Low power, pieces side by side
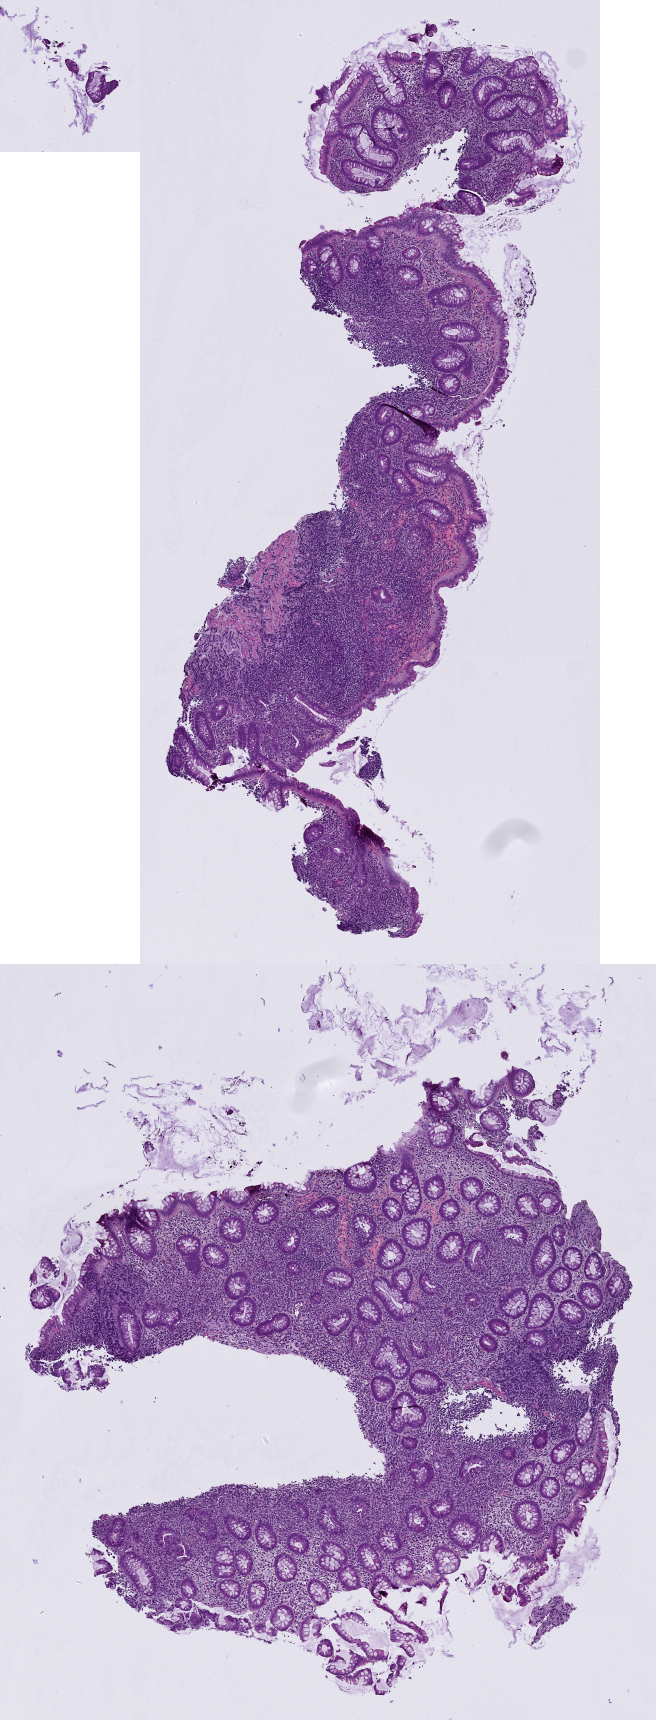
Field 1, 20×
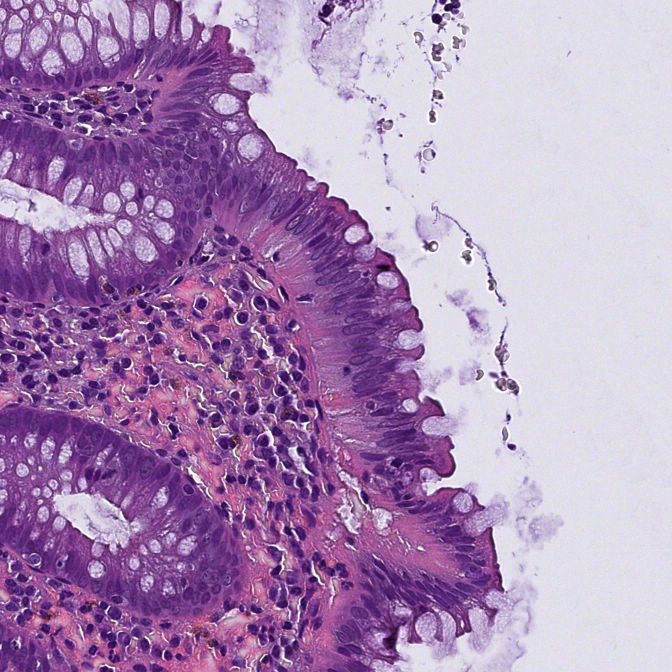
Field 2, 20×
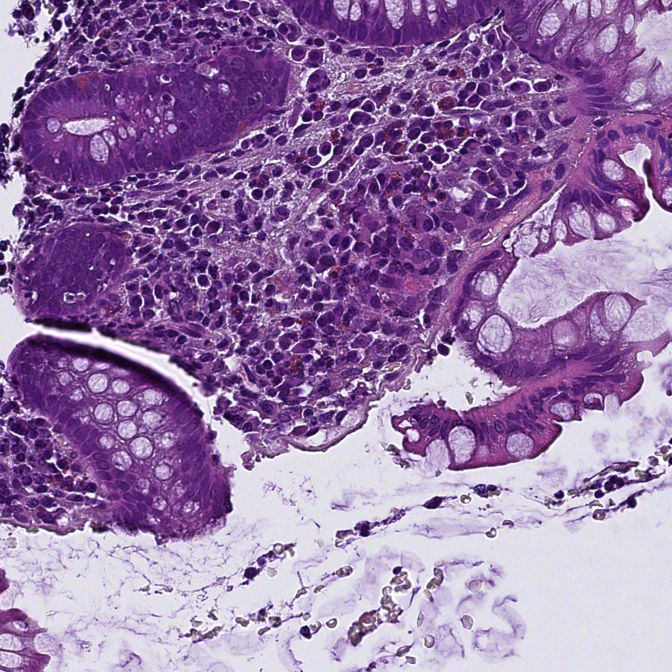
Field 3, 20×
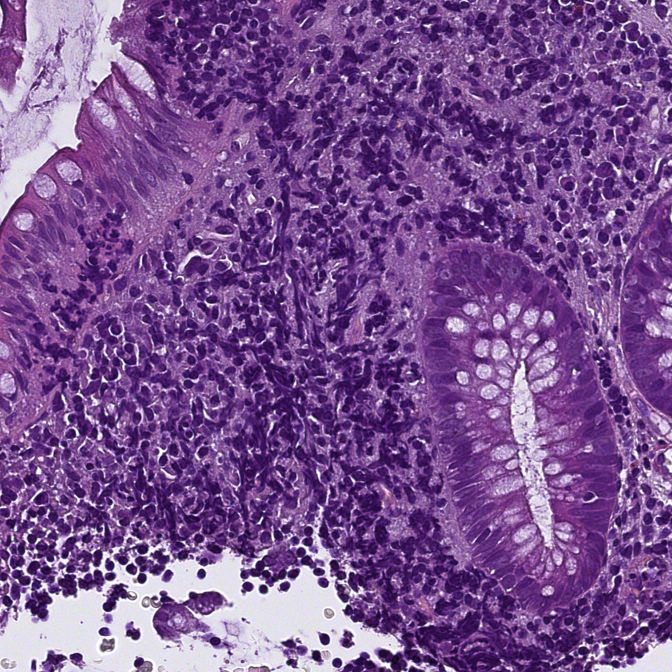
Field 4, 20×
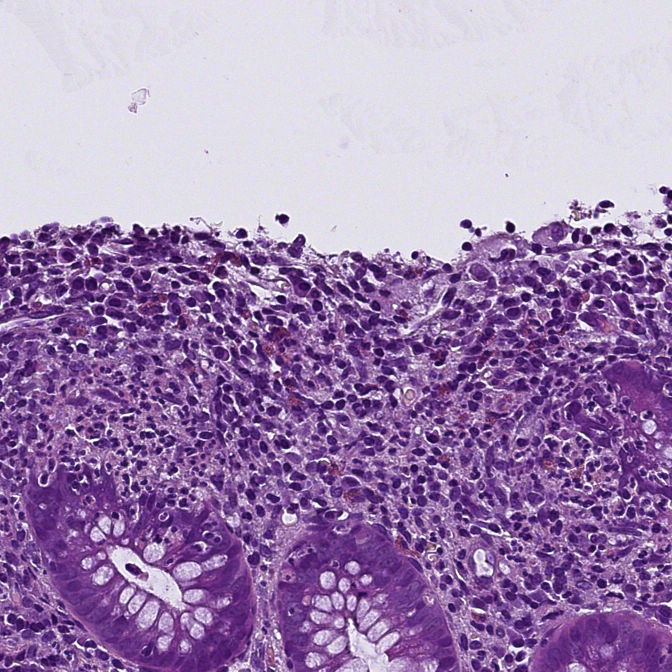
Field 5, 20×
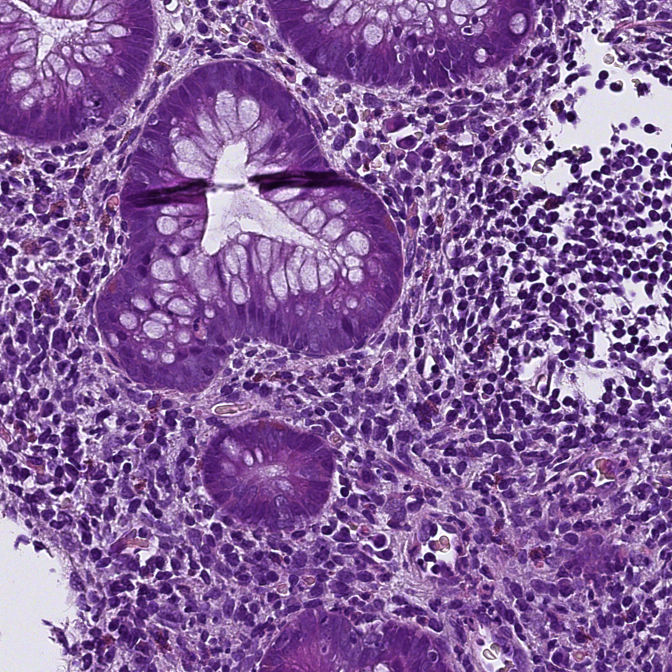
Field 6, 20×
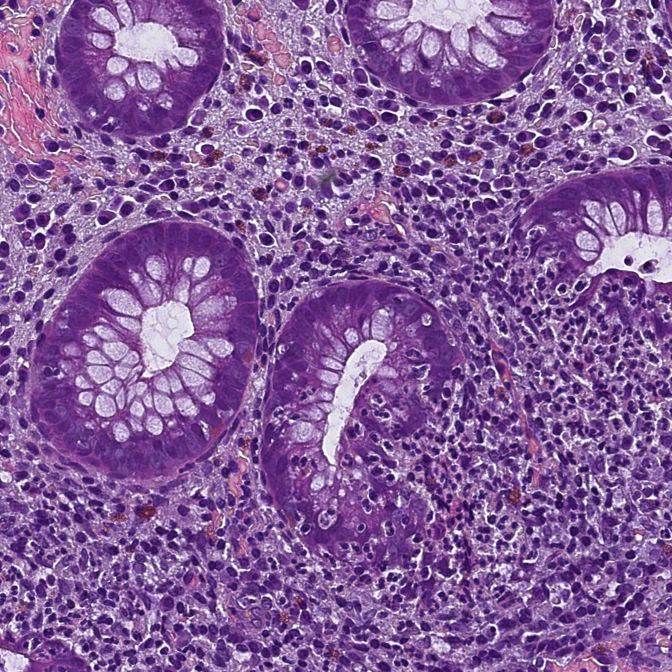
Colon biopsy, hematoxylin and eosin, low and high power.
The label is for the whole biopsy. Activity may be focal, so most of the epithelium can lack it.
Active colitis: neutrophils are present within the epithelium.